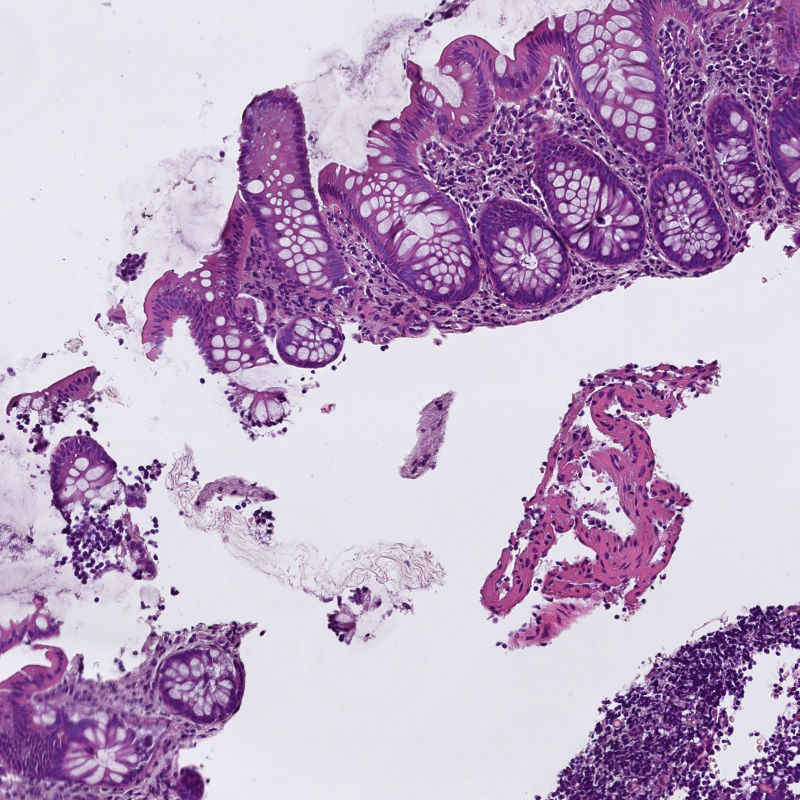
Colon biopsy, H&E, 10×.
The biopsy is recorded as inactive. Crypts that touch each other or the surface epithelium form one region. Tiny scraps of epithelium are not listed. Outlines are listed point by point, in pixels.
Epithelium:
(747, 0) (611, 0) (601, 12) (578, 11) (572, 25) (566, 15) (546, 18) (514, 47) (511, 57) (481, 37) (463, 36) (438, 62) (441, 74) (458, 86) (459, 101) (450, 102) (418, 65) (407, 61) (410, 102) (399, 116) (373, 126) (365, 166) (331, 163) (319, 172) (315, 184) (306, 121) (297, 98) (286, 89) (257, 96) (243, 113) (238, 191) (213, 253) (194, 271) (180, 275) (169, 270) (146, 296) (141, 342) (148, 357) (161, 354) (174, 324) (184, 319) (215, 373) (231, 375) (273, 362) (255, 305) (241, 296) (245, 255) (255, 233) (275, 275) (318, 301) (317, 312) (298, 314) (281, 331) (276, 343) (280, 357) (310, 370) (335, 361) (345, 338) (333, 311) (352, 310) (359, 293) (324, 219) (322, 203) (336, 205) (418, 296) (439, 305) (468, 299) (483, 276) (460, 207) (424, 175) (419, 162) (423, 144) (431, 137) (457, 145) (470, 141) (489, 126) (498, 101) (529, 96) (551, 67) (563, 61) (579, 98) (605, 133) (639, 162) (656, 164) (669, 147) (659, 27) (666, 18) (675, 18) (709, 33) (713, 25) (728, 22)
(718, 96) (706, 112) (714, 179) (732, 205) (742, 211) (750, 210) (761, 203) (767, 192) (759, 169) (757, 125) (740, 101) (732, 96)
(786, 94) (770, 115) (769, 153) (782, 185) (799, 201) (799, 95)
(799, 0) (780, 0) (773, 16) (772, 46) (775, 60) (783, 68) (799, 60)
(544, 129) (534, 141) (534, 180) (553, 221) (519, 202) (495, 198) (478, 222) (494, 288) (512, 306) (543, 307) (564, 292) (571, 276) (570, 251) (611, 268) (624, 266) (640, 255) (648, 235) (644, 212) (627, 184) (578, 142)
(669, 168) (649, 190) (656, 241) (667, 259) (682, 269) (716, 266) (729, 243) (728, 227) (703, 181) (684, 168)
(100, 374) (94, 367) (83, 368) (42, 391) (21, 394) (13, 401) (27, 412) (47, 414) (56, 421) (70, 405) (90, 395)
(52, 454) (48, 471) (52, 498) (64, 518) (70, 519) (77, 507) (87, 511) (109, 486) (117, 487) (112, 492) (117, 499) (125, 493) (127, 506) (144, 505) (142, 486) (126, 485) (114, 460) (93, 439) (82, 435) (68, 438)
(238, 389) (235, 405) (241, 411) (245, 421) (259, 428) (270, 428) (278, 425) (286, 417) (287, 399) (281, 390) (277, 388) (253, 389) (247, 386) (241, 386)
(44, 597) (36, 595) (32, 601) (33, 612) (22, 619) (11, 619) (6, 625) (0, 623) (0, 657) (16, 646) (44, 641) (59, 634) (61, 624) (58, 615) (48, 608)
(130, 523) (128, 525) (128, 528) (123, 531) (123, 542) (126, 548) (129, 550) (131, 557) (135, 559) (137, 564) (141, 565) (140, 568) (147, 572) (149, 577) (153, 576) (156, 570) (153, 562) (147, 554) (146, 547) (143, 545) (144, 540) (139, 536) (137, 526) (133, 527)
(339, 596) (336, 599) (338, 608) (326, 614) (327, 627) (340, 642) (348, 645) (356, 632) (358, 620) (350, 606) (342, 601) (342, 596)
(364, 585) (361, 588) (357, 587) (350, 590) (353, 595) (348, 597) (352, 602) (357, 605) (361, 604) (363, 606) (361, 613) (367, 611) (370, 608) (376, 608) (381, 604) (381, 599) (379, 597) (375, 597) (373, 599) (370, 598) (370, 590)
(0, 682) (0, 764) (30, 779) (124, 790) (148, 772) (170, 727) (166, 718) (35, 703) (64, 675) (68, 659) (57, 646) (47, 648) (48, 665) (30, 664)
(220, 642) (170, 655) (157, 674) (163, 703) (200, 725) (225, 722) (237, 711) (246, 689) (242, 661)
(183, 768) (179, 772) (177, 779) (177, 792) (181, 799) (203, 799) (203, 780) (197, 770) (191, 767)
Epithelium makes up about 40% of the tissue, in 16 regions, 6 cut by the border.